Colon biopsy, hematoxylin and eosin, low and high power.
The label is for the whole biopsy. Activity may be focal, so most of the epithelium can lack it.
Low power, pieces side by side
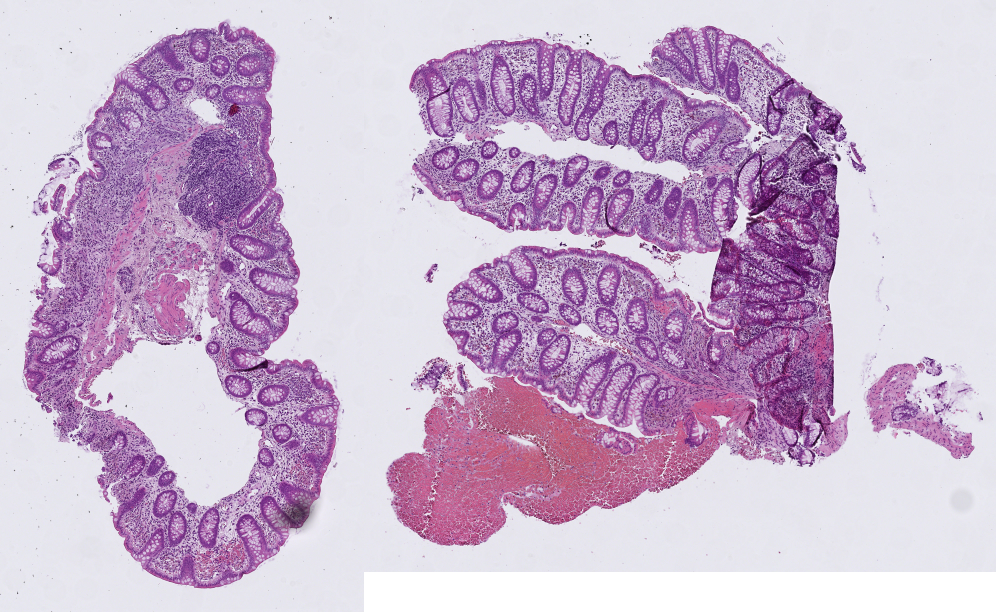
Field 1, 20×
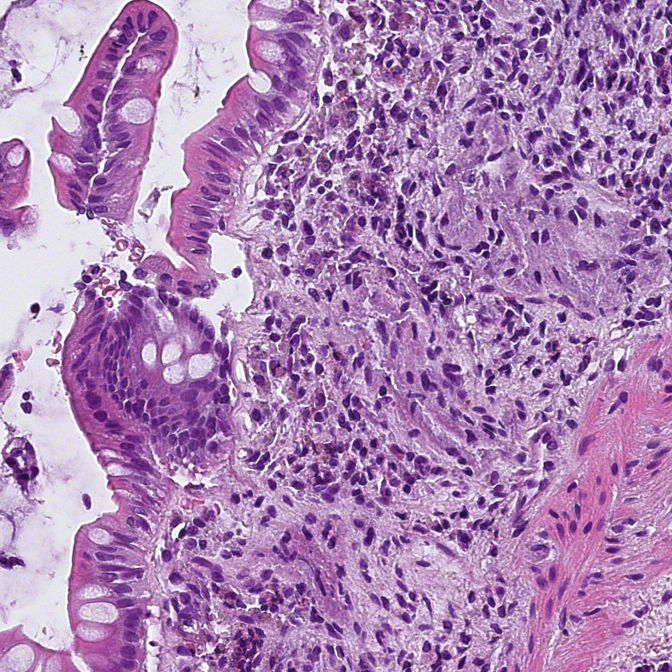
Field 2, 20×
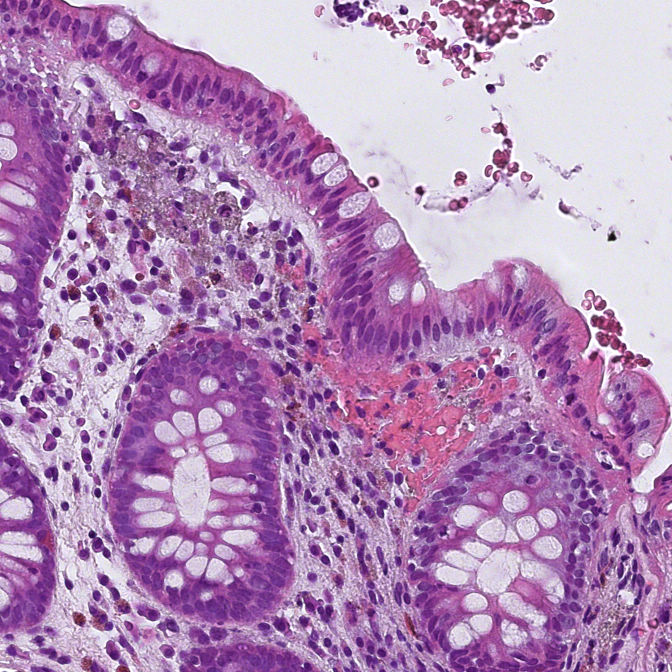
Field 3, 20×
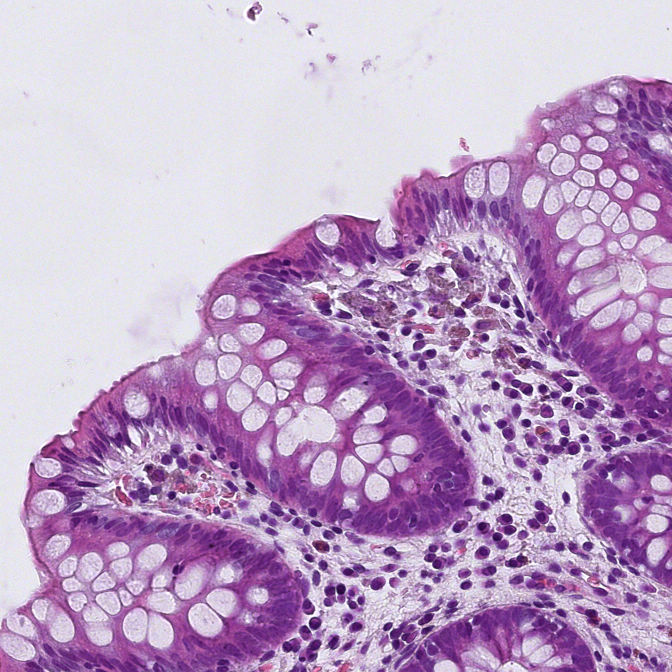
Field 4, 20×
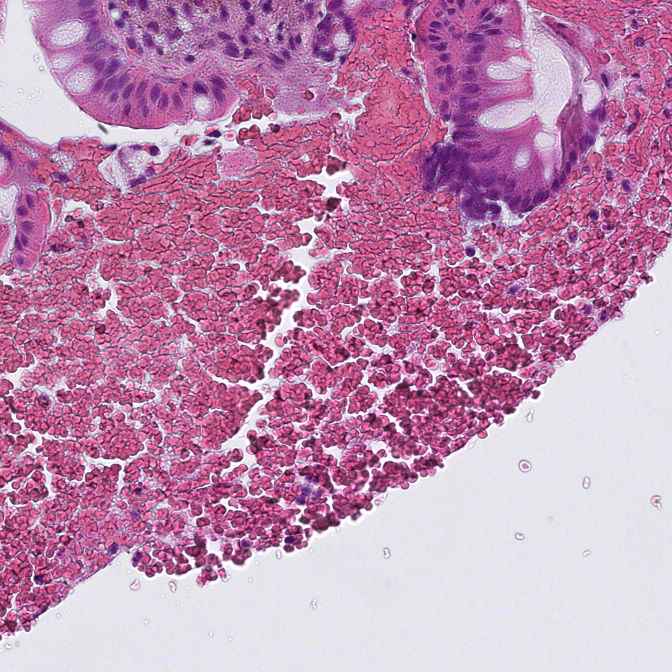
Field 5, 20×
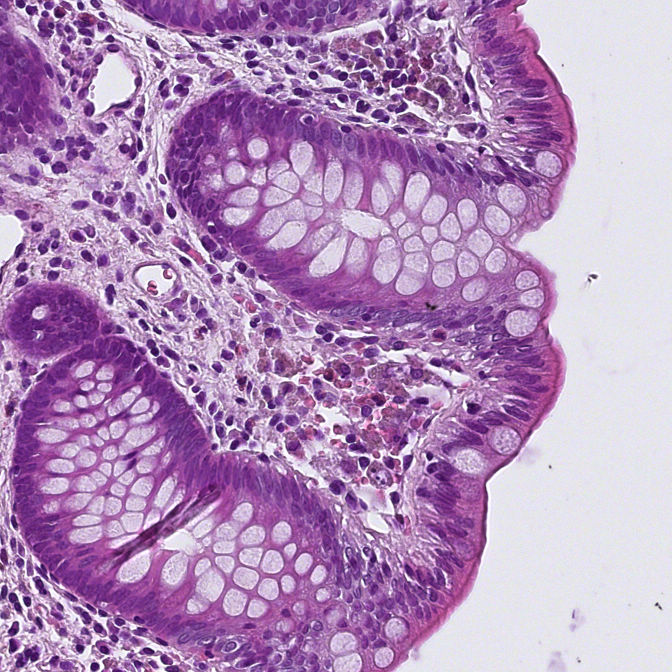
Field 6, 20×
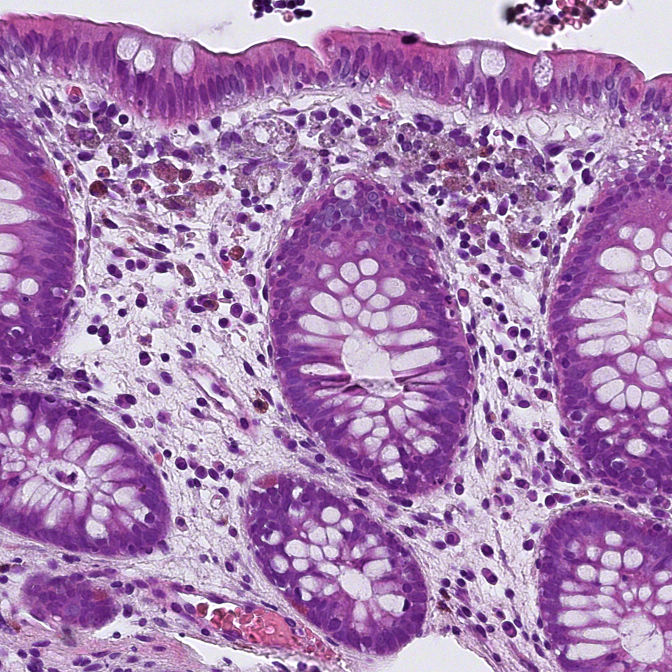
Colonic mucosa without active inflammation.